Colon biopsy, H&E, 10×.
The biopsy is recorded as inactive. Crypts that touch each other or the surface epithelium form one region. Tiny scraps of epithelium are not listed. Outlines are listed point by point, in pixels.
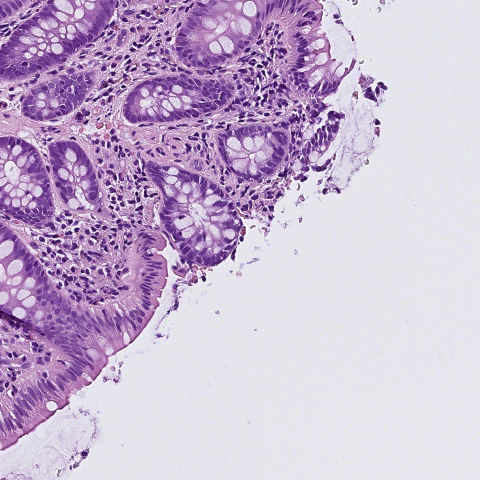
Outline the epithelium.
118,0 49,0 2,46 0,79 15,82 64,63 98,37
0,23 21,11 30,0 0,0
94,75 84,71 40,83 22,102 23,114 35,122 46,123 71,113 94,87
233,88 224,79 162,75 139,83 128,94 123,114 136,125 190,122 220,110
176,36 179,61 207,70 239,56 269,21 280,21 289,44 283,79 299,97 327,97 344,78 321,31 324,12 316,0 198,0
221,132 217,137 220,157 228,170 248,183 271,177 281,165 290,142 287,133 267,123
338,112 331,111 325,124 304,145 301,158 301,167 304,170 310,169 313,164 313,157 325,153 335,140 342,122 342,117
157,232 142,230 135,241 130,295 90,308 61,292 0,218 0,320 38,336 56,353 52,365 0,401 0,452 65,407 148,325 169,274 162,254 168,241
0,137 0,211 27,224 41,226 52,218 55,210 42,157 36,147 20,137
54,144 49,149 55,186 63,202 73,211 87,214 102,212 102,190 84,149 72,141
152,162 147,170 161,194 160,221 176,248 205,268 223,262 235,250 242,228 234,205 209,178 173,162
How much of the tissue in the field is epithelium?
About 50%.